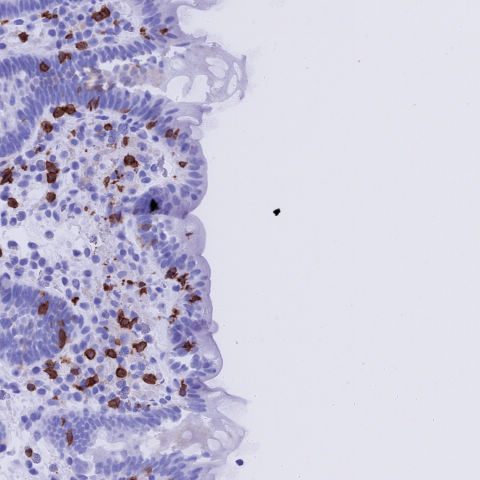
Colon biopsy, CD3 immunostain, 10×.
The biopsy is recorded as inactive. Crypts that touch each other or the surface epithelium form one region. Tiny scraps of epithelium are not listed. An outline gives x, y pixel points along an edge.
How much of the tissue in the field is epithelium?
About 50%.
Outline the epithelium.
(0, 0) (0, 24) (109, 1) (125, 5) (138, 21) (128, 40) (94, 50) (0, 57) (0, 161) (21, 152) (44, 118) (83, 110) (141, 122) (175, 165) (171, 178) (135, 201) (132, 215) (141, 249) (182, 291) (167, 325) (168, 369) (180, 379) (180, 401) (139, 414) (59, 410) (45, 417) (38, 433) (79, 478) (218, 479) (244, 433) (224, 410) (239, 397) (216, 381) (223, 366) (214, 339) (219, 325) (213, 319) (211, 268) (203, 256) (206, 230) (193, 212) (208, 189) (203, 128) (213, 104) (228, 97) (217, 86) (214, 63) (230, 56) (206, 36) (186, 31) (182, 12) (208, 11) (220, 0); excluding (207, 77) (206, 83) (209, 87) (209, 91) (203, 101) (174, 102) (163, 94) (167, 91) (167, 86) (173, 78) (179, 76) (185, 76) (187, 78) (182, 89) (183, 95) (187, 96) (195, 88) (195, 79) (199, 75) (204, 75)
(0, 275) (0, 361) (31, 366) (50, 360) (74, 337) (81, 318) (64, 299)